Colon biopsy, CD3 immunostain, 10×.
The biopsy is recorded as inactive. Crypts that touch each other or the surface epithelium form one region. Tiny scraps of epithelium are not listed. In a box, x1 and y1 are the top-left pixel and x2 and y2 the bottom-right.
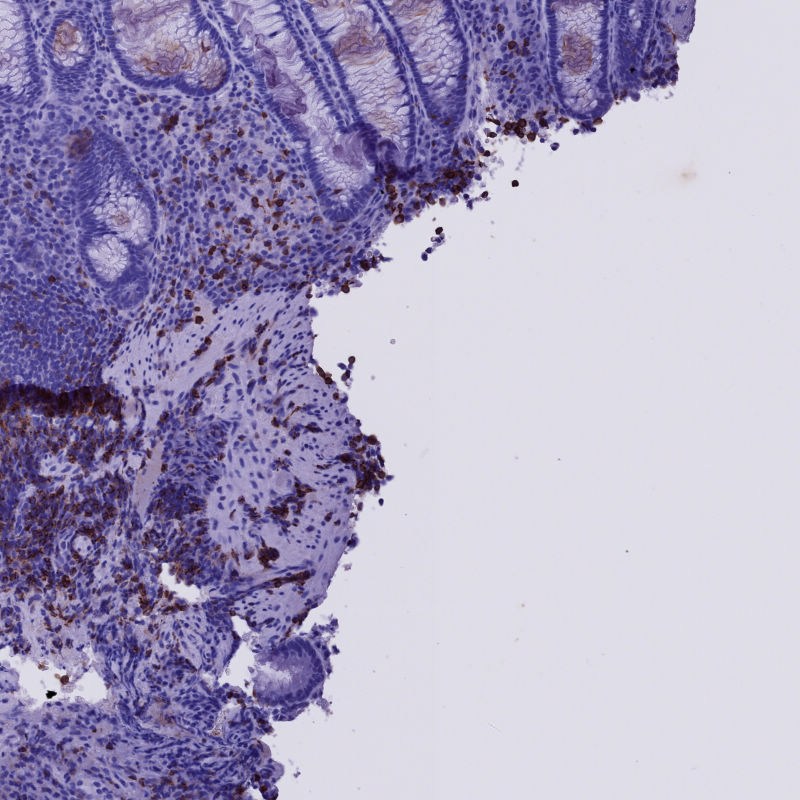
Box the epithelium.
x1=0 y1=0 x2=45 y2=108
x1=40 y1=7 x2=161 y2=311
x1=99 y1=0 x2=232 y2=96
x1=212 y1=0 x2=418 y2=222
x1=376 y1=0 x2=470 y2=135
x1=545 y1=0 x2=613 y2=120
x1=615 y1=0 x2=657 y2=94
x1=252 y1=638 x2=325 y2=706
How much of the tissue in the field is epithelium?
About 25%.